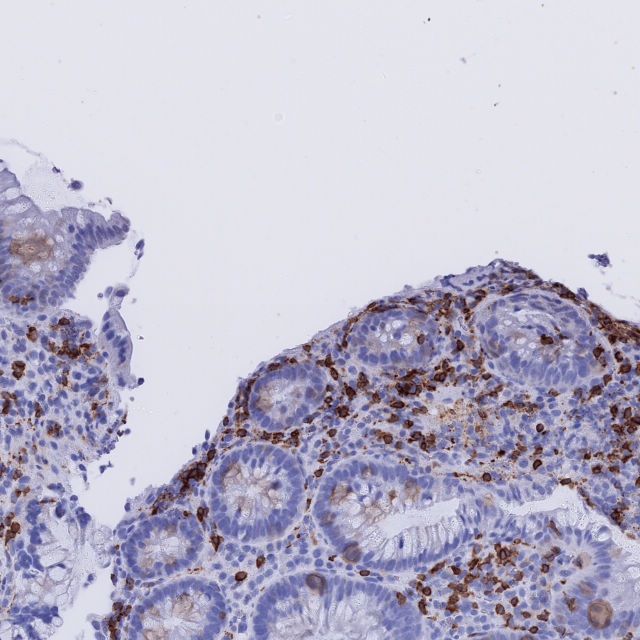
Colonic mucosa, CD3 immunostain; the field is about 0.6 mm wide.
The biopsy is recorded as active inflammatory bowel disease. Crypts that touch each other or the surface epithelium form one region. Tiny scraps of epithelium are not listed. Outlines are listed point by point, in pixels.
Epithelium:
0,159 0,301 32,318 65,303 93,256 125,240 131,221 120,211 45,210
118,283 115,286 108,286 103,292 104,297 108,300 108,308 100,321 99,341 112,361 112,371 116,379 125,385 134,379 131,370 134,345 120,309 129,288 123,283
312,359 285,359 268,365 249,384 247,405 256,424 271,431 285,431 298,425 322,401 325,376
351,323 348,344 369,367 411,367 434,355 439,326 421,309 386,304 368,309
483,315 488,350 499,369 533,384 564,390 605,364 586,319 562,301 513,294
108,525 96,530 85,510 54,496 28,503 28,543 13,566 14,587 0,617 0,639 49,639 57,633 79,587 113,555 115,538
280,447 257,444 232,452 212,476 211,519 224,535 243,542 272,540 297,520 304,498 302,465
320,486 313,515 331,546 350,564 406,574 438,563 490,532 522,547 568,548 578,553 583,571 557,598 555,618 587,639 617,639 639,631 639,562 618,541 616,530 602,520 575,517 571,506 526,513 510,509 551,498 556,485 548,480 514,482 485,493 454,474 353,459
196,521 178,512 142,523 124,546 124,558 131,573 142,579 154,579 188,569 196,562 204,546 204,536
227,603 212,581 180,580 156,590 136,607 127,639 217,639 227,620
253,616 254,639 419,639 422,634 417,610 396,590 318,572 276,582
Epithelium makes up about 45% of the tissue, in 11 regions, 5 cut by the border.